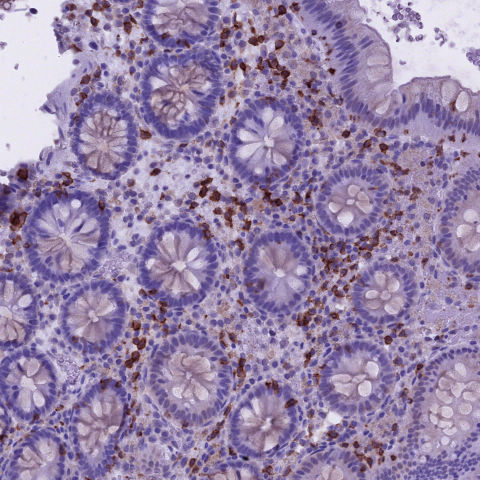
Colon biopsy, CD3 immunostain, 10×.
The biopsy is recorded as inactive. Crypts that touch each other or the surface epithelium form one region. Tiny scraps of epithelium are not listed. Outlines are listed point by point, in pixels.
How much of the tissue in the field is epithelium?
About 50%.
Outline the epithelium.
103,92 80,107 72,123 71,149 86,173 113,180 135,163 138,126 127,101
209,49 164,54 144,71 143,117 167,139 195,136 219,108 224,78 218,57
142,24 161,45 188,47 202,41 215,29 222,14 223,0 147,0
290,99 256,99 233,120 228,157 234,172 252,187 275,183 300,159 307,131
290,0 320,39 339,97 357,122 468,150 443,202 438,247 456,271 479,275 479,90 450,76 397,85 389,44 364,22 359,0
56,190 36,205 28,220 25,255 43,278 75,282 91,275 104,259 111,217 105,205 86,191
174,221 150,235 141,251 138,272 146,293 167,307 185,308 212,291 222,250 208,230
277,230 263,234 250,246 243,261 243,284 261,310 286,316 311,291 315,265 301,240 291,232
380,167 357,162 338,169 323,181 316,212 330,231 342,236 361,235 379,221 392,198 392,184
35,349 11,353 0,367 0,443 10,430 10,411 22,421 40,420 59,397 56,368 44,353
13,272 0,274 0,348 26,343 37,331 38,296 25,276
107,280 82,286 62,307 60,327 64,338 84,354 111,349 124,331 127,301 121,290
111,378 91,386 71,411 74,453 80,470 89,479 103,479 119,467 139,469 137,459 125,462 121,458 130,398 122,384
196,332 173,337 158,348 151,358 147,381 165,415 184,429 201,427 215,419 231,392 232,365 228,354 210,337
288,385 266,382 250,390 229,423 229,438 246,458 217,462 205,479 263,479 253,460 275,455 299,424 295,392
479,348 452,348 419,372 403,439 382,465 330,449 290,479 479,479
370,341 339,345 319,369 321,396 340,414 365,414 392,397 396,371 388,354
376,262 355,277 350,294 354,311 374,325 400,322 416,306 419,296 416,276 399,263
61,438 41,429 25,437 11,456 7,478 64,479 67,458